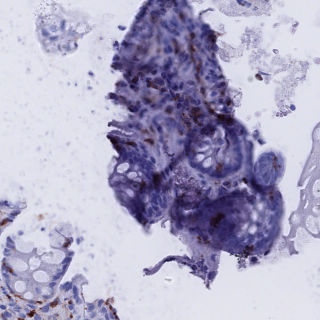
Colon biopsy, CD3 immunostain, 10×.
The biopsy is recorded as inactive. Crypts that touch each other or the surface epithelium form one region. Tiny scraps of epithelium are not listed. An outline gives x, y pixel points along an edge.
Epithelium:
(203, 114) (186, 132) (182, 154) (188, 166) (201, 176) (223, 181) (241, 168) (246, 154) (244, 137) (238, 124) (228, 115)
(319, 121) (310, 133) (310, 151) (296, 182) (299, 197) (295, 209) (286, 212) (281, 182) (287, 164) (275, 150) (263, 152) (253, 163) (247, 185) (234, 189) (218, 203) (210, 227) (217, 245) (236, 257) (261, 258) (282, 243) (295, 255) (300, 236) (319, 240)
(65, 225) (50, 235) (47, 251) (29, 246) (22, 239) (27, 234) (25, 229) (7, 237) (2, 249) (0, 274) (12, 298) (28, 306) (38, 306) (58, 294) (75, 256) (71, 247) (74, 236)
(110, 132) (107, 139) (113, 157) (107, 183) (114, 198) (138, 223) (158, 222) (176, 198) (174, 186) (158, 170) (157, 160) (143, 143)
(84, 304) (83, 319) (119, 319) (112, 308) (99, 298)
Epithelium makes up about 35% of the tissue, in 5 regions, 3 cut by the border.